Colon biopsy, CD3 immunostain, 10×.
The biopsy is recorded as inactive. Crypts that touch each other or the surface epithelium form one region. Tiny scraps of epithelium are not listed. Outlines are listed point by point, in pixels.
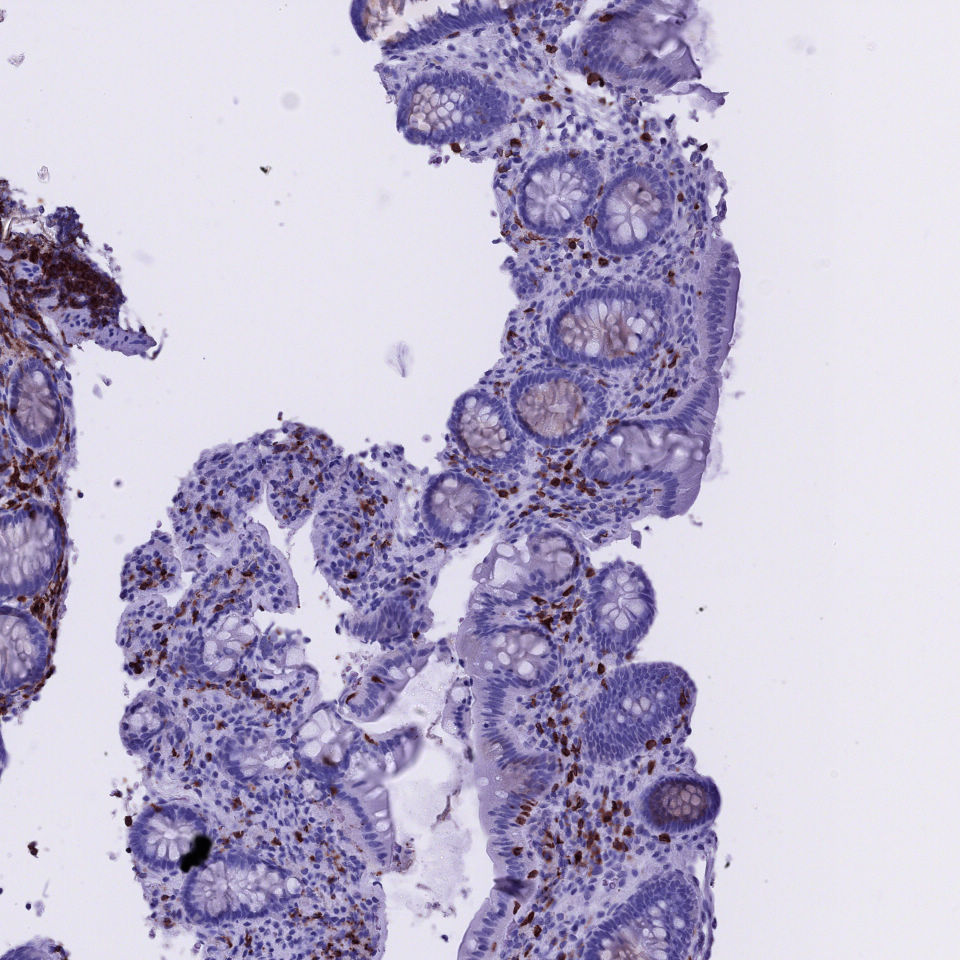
Epithelium makes up about 40% of the tissue, in 25 regions, 8 cut by the border.
Epithelium:
350,19 358,36 371,41 393,22 395,16 401,16 409,3 428,0 353,0
381,50 389,55 425,48 480,25 528,15 549,0 453,1 450,5 454,12 439,7 434,13 422,16 415,24 407,23 403,31 397,31 381,42
508,96 496,84 466,69 453,67 425,73 401,94 396,123 413,144 443,146 479,142 505,126
559,49 558,61 568,73 668,93 699,73 684,37 697,10 695,0 625,0
581,151 557,151 541,157 520,182 519,214 536,233 564,236 587,214 601,174
721,237 709,241 697,281 700,355 694,385 670,415 619,421 582,459 586,474 602,486 650,484 654,510 664,519 689,511 699,494 734,340 741,273 734,247
650,166 632,165 606,186 592,228 600,248 617,255 635,254 655,243 671,223 673,195
31,358 19,364 12,375 9,416 21,439 39,449 57,438 64,413 51,372 41,361
604,384 569,370 533,372 512,384 509,395 527,436 545,447 563,447 594,429 605,414
522,272 517,277 514,283 514,288 521,298 525,300 535,300 542,294 545,288 545,282 535,271 528,270
674,296 650,284 582,291 557,312 550,343 569,363 632,369 652,357 665,340 677,308
50,506 30,503 0,515 0,598 39,593 62,564 66,523
449,470 430,480 422,499 422,513 433,535 452,547 480,528 491,508 491,499 480,482
466,391 455,401 448,420 460,449 472,461 497,470 519,463 525,446 502,402 482,390
1,606 0,689 36,684 43,679 51,663 47,638 29,615 10,606
182,656 187,671 214,682 235,678 243,664 250,662 262,681 283,683 278,691 281,695 300,687 315,673 301,658 303,645 295,632 280,627 263,630 249,608 232,603 214,611 187,642
408,591 391,596 373,613 340,617 339,627 354,639 403,645 395,653 379,656 357,690 338,704 314,705 297,718 288,738 244,728 229,736 218,751 227,774 252,786 271,782 293,767 307,770 301,782 303,794 311,800 331,796 340,804 359,846 385,873 405,873 411,865 396,835 386,783 417,761 424,737 414,724 384,733 370,733 360,725 387,715 436,652 436,645 425,635 432,614
558,528 515,531 501,537 473,572 475,586 458,628 456,648 467,674 450,686 441,717 456,740 474,738 477,758 470,771 471,782 477,791 478,819 494,879 462,937 456,959 493,959 508,921 535,891 522,831 537,801 563,770 553,754 526,751 508,719 519,694 551,680 559,669 560,653 540,628 504,618 509,609 575,580 580,554 574,538
621,559 604,566 589,586 589,632 605,653 618,653 636,643 655,616 651,581 641,567
149,692 141,693 127,706 119,724 122,743 135,754 144,753 171,722 167,705
686,672 666,662 645,662 606,677 580,711 576,731 585,757 610,766 650,745 692,697
130,828 128,844 139,861 156,870 187,873 180,898 197,924 258,920 282,911 302,894 295,875 269,859 244,851 209,853 207,823 189,806 150,806
696,891 676,869 655,872 587,942 584,959 681,959 695,930
715,784 699,776 659,779 641,795 640,816 647,825 660,832 690,830 716,816 721,797
0,958 0,959 49,959 40,952 27,945 23,945 11,949